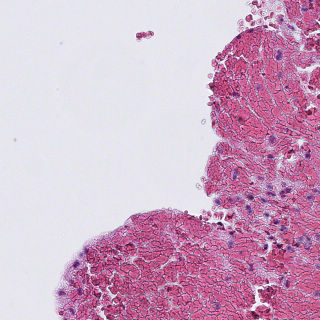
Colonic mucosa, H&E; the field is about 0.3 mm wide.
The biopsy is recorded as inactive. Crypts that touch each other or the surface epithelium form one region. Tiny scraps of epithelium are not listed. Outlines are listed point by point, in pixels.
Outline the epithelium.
There is no epithelium in this field.